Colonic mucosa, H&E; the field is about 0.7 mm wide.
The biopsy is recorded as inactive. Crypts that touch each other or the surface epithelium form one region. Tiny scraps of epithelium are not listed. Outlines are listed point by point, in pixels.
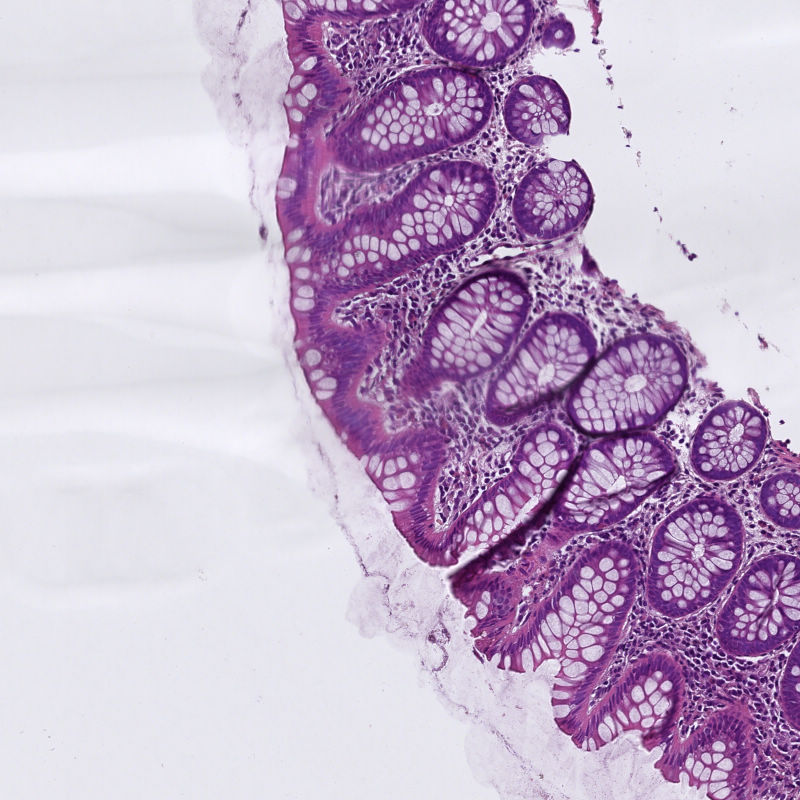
Epithelium:
284,0 292,74 282,106 289,139 274,200 296,357 316,404 421,560 447,568 466,551 481,549 451,585 474,621 475,645 511,673 555,660 554,720 577,747 598,749 636,734 647,751 660,751 656,767 667,781 704,789 709,799 754,799 751,718 730,706 681,739 685,680 671,658 647,656 591,707 637,592 639,565 630,547 609,541 588,549 517,630 522,587 513,576 490,570 534,533 547,545 566,543 620,522 670,484 678,467 653,429 690,385 680,346 643,332 599,350 585,321 556,312 539,319 509,354 531,309 529,286 501,267 464,281 429,317 405,367 406,393 423,398 443,383 463,385 498,367 484,399 489,421 505,427 564,400 567,421 588,442 576,449 559,426 537,425 521,439 510,473 456,521 439,526 435,498 447,459 444,436 432,426 386,428 380,408 360,397 366,369 385,343 383,326 372,317 350,325 335,319 343,301 474,240 490,221 498,189 478,162 445,161 422,170 392,199 327,223 318,216 321,175 329,165 376,173 474,138 494,106 475,70 504,65 527,42 536,17 532,0 437,0 421,30 456,65 406,73 331,131 328,122 349,91 325,48 327,25 402,14 423,0
541,75 524,77 515,84 504,105 506,127 515,139 527,146 538,146 551,137 565,134 572,119 564,90
544,28 541,34 541,42 545,47 569,48 573,44 574,29 567,21 555,20
573,159 542,162 516,189 513,216 532,237 546,241 562,237 580,227 592,211 593,185
714,496 679,508 653,538 646,594 664,615 681,618 713,602 742,562 742,519
743,400 731,400 718,406 696,430 690,462 695,472 708,481 733,480 748,472 761,458 769,433 768,423 758,410
782,472 763,485 760,506 774,524 788,530 799,530 799,475
798,558 774,554 750,567 715,625 727,652 741,657 761,655 799,631
799,641 788,659 784,676 780,686 780,702 784,710 785,716 790,724 799,730
Epithelium makes up about 60% of the tissue, in 9 regions, 4 cut by the border.